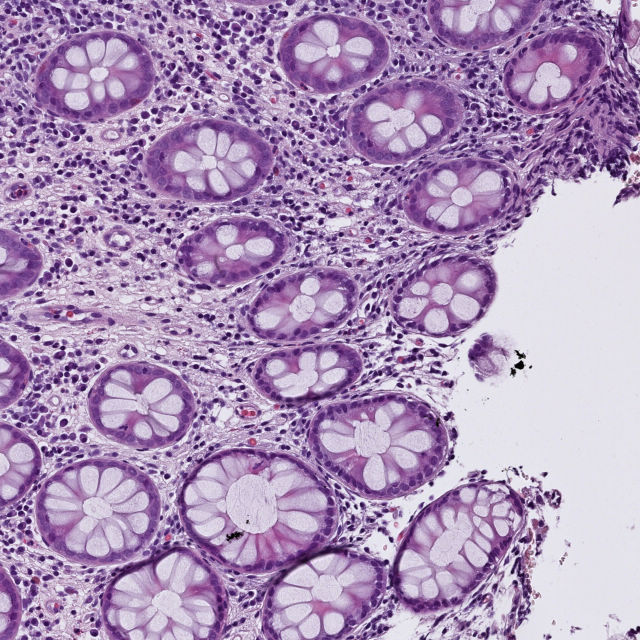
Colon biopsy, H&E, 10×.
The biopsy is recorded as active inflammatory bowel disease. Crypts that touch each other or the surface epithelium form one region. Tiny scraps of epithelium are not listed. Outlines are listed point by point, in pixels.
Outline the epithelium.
144,47 119,32 94,32 63,43 36,78 40,101 77,121 106,119 135,107 156,77
146,157 145,171 157,190 200,204 223,203 251,192 273,161 266,142 252,131 220,120 180,125
282,39 279,58 290,80 322,94 344,91 367,81 379,72 389,55 388,44 378,29 365,21 333,14 316,14 299,22
456,92 422,79 387,84 351,110 348,138 375,162 407,162 438,145 457,126 462,107; excluding 370,112 373,107 382,105 394,112 409,111 413,118 408,123 401,120 398,123 399,126 395,128 390,135 384,133 380,129 380,127 390,123 392,119 389,116 386,116 384,118 373,120 370,118
429,20 436,34 453,46 483,50 523,31 535,19 542,0 430,0
596,39 574,29 536,39 506,65 507,94 517,106 534,114 568,104 603,63 605,54; excluding 555,69 557,72 556,77 558,79 568,81 569,83 568,88 565,91 560,91 555,96 553,94 552,86 549,84 545,87 546,94 543,97 540,96 535,92 535,88 539,82 542,73 544,71 549,71 552,69
621,0 618,21 620,26 620,37 623,45 630,49 639,41 639,21 636,19 632,20 630,18 630,2 628,0
1,228 0,300 32,285 43,265 37,250 17,235
287,239 261,219 220,219 183,243 180,262 186,273 197,281 235,285 273,267 287,250
492,267 467,253 443,255 426,263 394,293 391,311 395,320 410,331 438,339 472,328 485,316 497,292
510,172 479,158 445,162 415,181 406,196 406,212 435,233 470,234 504,216 517,188
0,339 1,410 13,403 26,388 30,367 19,351
109,368 89,398 91,419 101,433 142,450 167,446 185,434 195,402 178,376 147,362
356,284 335,269 289,274 262,291 248,309 248,326 265,340 293,342 336,329 352,314
363,364 353,349 338,343 284,349 258,362 253,382 277,404 302,406 341,392 359,376; excluding 309,356 313,363 312,369 317,375 315,381 301,395 284,396 284,389 276,382 287,376 299,375 304,370 304,359
486,335 480,339 469,352 468,361 471,366 484,374 494,373 498,368 498,357 503,355 504,351 495,344 490,336
7,422 0,422 0,454 8,462 0,475 0,509 23,496 36,481 43,466 35,442
87,459 44,484 36,501 39,530 52,549 76,563 130,559 157,530 160,495 146,474 127,463
201,461 177,496 182,522 222,565 277,573 261,618 267,639 342,639 375,611 385,570 375,557 326,545 338,512 315,470 288,453 228,449; excluding 280,600 280,593 284,589 290,589 294,586 289,581 289,577 299,568 308,568 319,578 332,576 335,579 339,579 355,570 358,571 353,580 340,589 339,595 342,600 340,603 325,601 318,597 313,597 307,601 283,603; excluding 291,479 291,485 275,496 278,510 275,523 262,533 240,530 219,507 219,502 227,497 231,484 243,477 265,476 270,483
426,403 385,393 333,404 314,419 308,440 317,460 361,495 403,497 436,474 448,443; excluding 382,413 388,419 388,425 384,430 389,437 389,444 378,450 377,455 382,465 382,482 374,484 367,478 367,469 372,462 371,457 364,455 357,447 330,448 326,444 326,437 354,438 361,425 376,424 379,414
518,493 488,481 472,482 426,506 412,520 393,562 391,580 401,602 420,615 463,603 526,525; excluding 448,514 451,515 454,522 457,522 461,517 465,517 470,525 470,534 465,539 458,552 462,559 462,564 460,566 454,562 439,565 432,559 432,552 437,542 449,530 447,524
0,565 0,639 14,639 20,625 22,602 12,580
220,577 181,546 127,566 101,603 109,638 220,639 229,612; excluding 186,562 188,567 182,577 182,589 177,593 177,595 180,600 180,608 189,618 190,622 186,624 176,620 171,616 167,616 165,618 164,625 160,629 156,630 153,628 153,622 156,619 156,615 150,613 150,610 154,604 154,599 163,592 169,592 173,590 174,579 177,576 178,569 183,562
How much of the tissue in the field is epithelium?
About 40%.